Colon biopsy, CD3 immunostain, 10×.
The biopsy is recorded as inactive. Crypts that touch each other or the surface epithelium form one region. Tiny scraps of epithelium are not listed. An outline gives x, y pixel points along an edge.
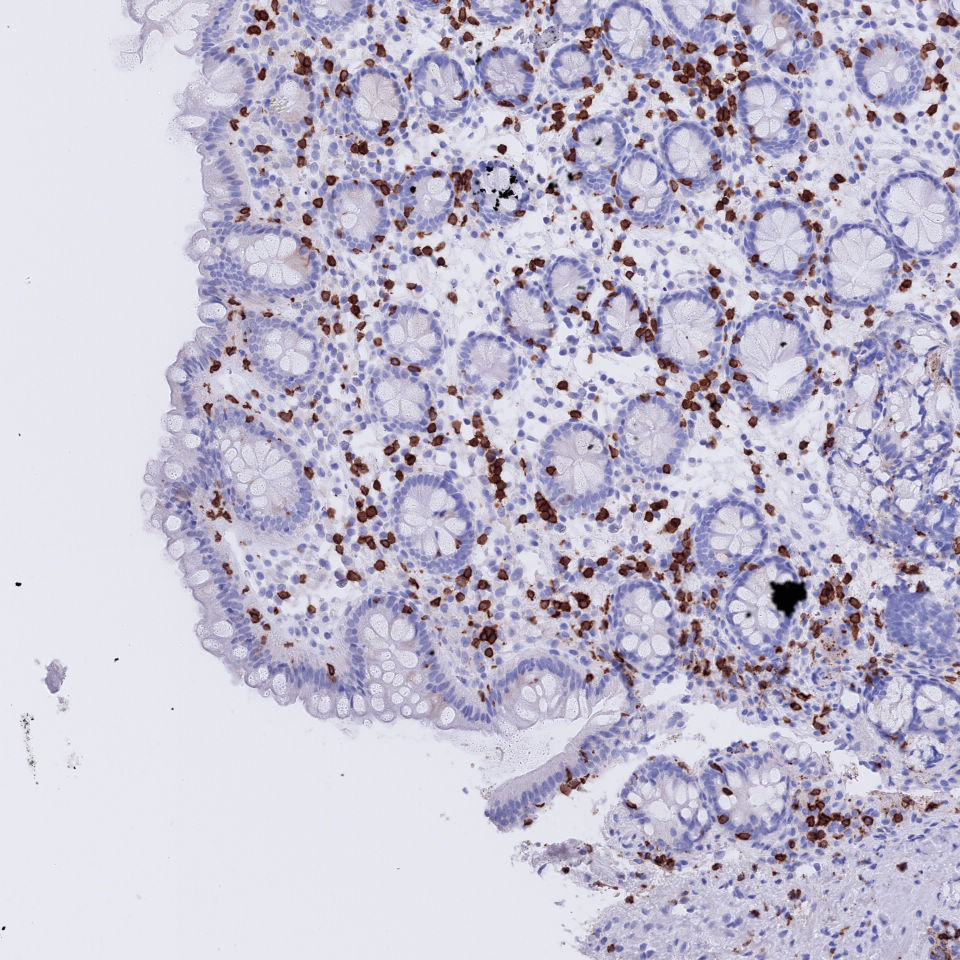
Epithelium:
(125, 0) (128, 16) (140, 25) (135, 53) (141, 60) (153, 30) (170, 36) (185, 5) (208, 5) (207, 15) (197, 19) (192, 46) (180, 53) (201, 66) (200, 80) (185, 88) (173, 119) (201, 156) (201, 229) (191, 236) (187, 252) (200, 274) (196, 314) (202, 324) (165, 371) (169, 437) (146, 471) (141, 494) (154, 501) (149, 520) (165, 538) (165, 551) (171, 554) (182, 545) (175, 561) (198, 604) (203, 649) (279, 706) (299, 701) (321, 721) (391, 724) (402, 718) (441, 732) (502, 738) (508, 728) (520, 733) (545, 720) (586, 718) (559, 754) (488, 795) (484, 815) (501, 833) (530, 825) (557, 795) (567, 796) (612, 766) (627, 763) (630, 754) (646, 759) (605, 817) (616, 845) (689, 855) (715, 828) (741, 842) (779, 832) (789, 812) (791, 776) (822, 781) (834, 769) (830, 753) (818, 754) (805, 741) (776, 734) (766, 749) (711, 761) (697, 775) (679, 760) (648, 754) (646, 746) (658, 734) (684, 729) (686, 714) (668, 714) (665, 702) (645, 705) (638, 681) (622, 667) (584, 671) (558, 656) (536, 653) (501, 669) (475, 695) (451, 672) (419, 610) (389, 594) (372, 594) (346, 612) (343, 656) (336, 664) (289, 651) (262, 630) (232, 550) (203, 510) (223, 509) (250, 543) (287, 545) (313, 512) (313, 474) (292, 443) (260, 417) (217, 397) (210, 380) (228, 361) (249, 365) (270, 390) (290, 394) (308, 386) (321, 364) (316, 334) (292, 319) (253, 308) (312, 293) (323, 264) (307, 236) (260, 221) (253, 212) (233, 143) (259, 89) (256, 69) (232, 37) (242, 0) (175, 0) (181, 2) (159, 21) (148, 14) (162, 0)
(294, 71) (282, 73) (273, 79) (263, 103) (264, 125) (274, 137) (282, 140) (297, 138) (316, 121) (317, 94) (314, 86)
(296, 0) (307, 25) (323, 35) (348, 32) (360, 19) (366, 0)
(369, 63) (340, 88) (339, 100) (352, 128) (367, 139) (378, 140) (404, 118) (408, 99) (393, 73)
(432, 52) (420, 58) (412, 71) (412, 94) (427, 117) (450, 123) (468, 108) (469, 84) (456, 60) (444, 53)
(468, 0) (473, 12) (492, 27) (515, 25) (524, 16) (527, 0)
(496, 45) (487, 50) (477, 63) (476, 72) (481, 87) (491, 101) (500, 107) (511, 110) (522, 107) (529, 101) (535, 87) (534, 69) (527, 56) (515, 47)
(549, 0) (548, 13) (554, 24) (564, 32) (578, 33) (592, 23) (594, 0)
(572, 43) (561, 47) (554, 54) (549, 74) (560, 89) (577, 92) (595, 84) (599, 76) (599, 64) (586, 45)
(566, 137) (565, 155) (573, 184) (582, 194) (594, 197) (613, 190) (623, 210) (643, 228) (663, 229) (679, 207) (669, 177) (693, 192) (702, 192) (720, 178) (726, 165) (724, 150) (693, 121) (681, 121) (663, 133) (662, 162) (646, 151) (626, 156) (622, 129) (610, 115) (588, 118)
(613, 2) (601, 20) (608, 48) (621, 65) (635, 73) (653, 68) (662, 48) (662, 26) (649, 9) (635, 0)
(659, 0) (665, 16) (683, 37) (698, 45) (712, 45) (719, 39) (717, 0)
(736, 0) (734, 16) (750, 49) (789, 74) (807, 74) (818, 67) (821, 38) (785, 0)
(742, 82) (735, 91) (736, 111) (749, 139) (772, 157) (797, 150) (805, 139) (806, 121) (796, 95) (781, 80) (767, 75)
(877, 33) (855, 50) (855, 82) (875, 105) (895, 110) (908, 107) (930, 88) (927, 54) (898, 31)
(352, 179) (340, 182) (325, 198) (323, 219) (340, 246) (353, 256) (362, 256) (380, 247) (392, 221) (382, 194) (370, 182)
(421, 166) (407, 174) (397, 186) (398, 207) (417, 232) (432, 235) (452, 218) (455, 191) (445, 171)
(485, 161) (472, 173) (472, 196) (488, 223) (505, 226) (527, 211) (527, 179) (510, 162)
(585, 262) (562, 255) (539, 283) (518, 279) (507, 286) (499, 299) (506, 334) (527, 348) (547, 348) (557, 332) (558, 315) (579, 312) (595, 290) (596, 278)
(782, 198) (752, 209) (743, 241) (752, 267) (775, 284) (799, 279) (816, 259) (812, 222) (803, 209)
(941, 179) (918, 169) (891, 176) (874, 203) (881, 225) (849, 222) (828, 237) (820, 261) (831, 304) (871, 310) (897, 290) (905, 262) (943, 260) (959, 247) (959, 208); excluding (879, 237) (883, 241) (883, 245) (880, 249) (875, 248) (876, 251) (872, 257) (877, 259) (880, 256) (887, 254) (891, 258) (887, 261) (883, 261) (881, 266) (867, 269) (866, 271) (869, 278) (873, 278) (877, 281) (875, 285) (872, 285) (867, 281) (855, 281) (850, 275) (841, 270) (842, 259) (840, 253) (845, 250) (846, 245) (849, 242) (862, 249) (865, 253) (868, 253) (872, 248) (872, 243) (875, 238); excluding (892, 190) (896, 187) (900, 187) (911, 198) (917, 210) (914, 211) (908, 208) (899, 210) (893, 207) (890, 204)
(412, 300) (393, 304) (376, 324) (387, 356) (372, 369) (366, 386) (374, 419) (397, 436) (422, 433) (436, 417) (433, 392) (422, 374) (439, 363) (445, 343) (433, 313)
(470, 334) (461, 343) (456, 356) (457, 374) (462, 384) (473, 395) (500, 399) (514, 391) (522, 368) (513, 348) (504, 337) (493, 332)
(599, 303) (595, 335) (608, 352) (629, 358) (647, 349) (659, 367) (688, 378) (703, 378) (717, 371) (725, 319) (717, 301) (707, 293) (670, 293) (649, 312) (630, 287) (613, 285)
(764, 308) (738, 325) (725, 373) (743, 410) (778, 427) (801, 413) (822, 380) (820, 360) (808, 329) (795, 315); excluding (802, 358) (804, 365) (801, 370) (788, 378) (777, 390) (779, 396) (776, 399) (771, 399) (766, 393) (768, 383) (758, 373) (766, 373) (774, 364) (779, 364) (796, 357)
(899, 311) (849, 356) (825, 483) (851, 537) (942, 569) (959, 556) (959, 335) (949, 358) (946, 329)
(453, 468) (408, 477) (396, 487) (391, 500) (391, 522) (398, 541) (418, 565) (434, 574) (455, 574) (467, 566) (477, 544) (474, 517) (453, 483) (459, 477)
(681, 411) (660, 394) (639, 394) (617, 413) (615, 446) (592, 425) (563, 422) (540, 443) (538, 479) (559, 509) (582, 516) (614, 496) (619, 452) (649, 479) (672, 476) (691, 442) (690, 425)
(716, 499) (701, 513) (696, 556) (713, 576) (737, 575) (725, 599) (727, 622) (746, 650) (766, 658) (784, 645) (806, 592) (790, 563) (777, 556) (756, 560) (769, 539) (761, 512) (735, 496)
(621, 584) (609, 596) (610, 625) (619, 656) (646, 672) (665, 669) (679, 647) (673, 601) (647, 580)
(879, 584) (869, 600) (875, 598) (884, 605) (870, 608) (891, 644) (922, 661) (946, 666) (959, 661) (959, 614) (938, 599) (925, 581) (912, 584) (897, 576) (891, 584)
(869, 673) (859, 706) (869, 727) (913, 767) (939, 766) (959, 740) (959, 690) (932, 677) (915, 678) (884, 668)
Epithelium makes up about 45% of the tissue, in 32 regions, 11 cut by the border.